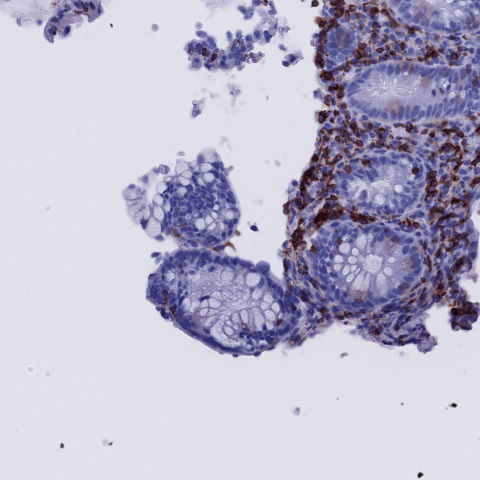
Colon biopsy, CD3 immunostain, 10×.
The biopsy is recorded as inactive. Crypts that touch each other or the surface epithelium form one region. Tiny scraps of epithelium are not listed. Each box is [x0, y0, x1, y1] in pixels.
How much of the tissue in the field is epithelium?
About 45%.
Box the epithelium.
[44, 0, 103, 42]
[186, 29, 272, 70]
[323, 27, 355, 61]
[346, 61, 479, 123]
[389, 0, 479, 34]
[124, 153, 241, 245]
[146, 249, 299, 359]
[308, 224, 422, 313]
[338, 155, 423, 217]